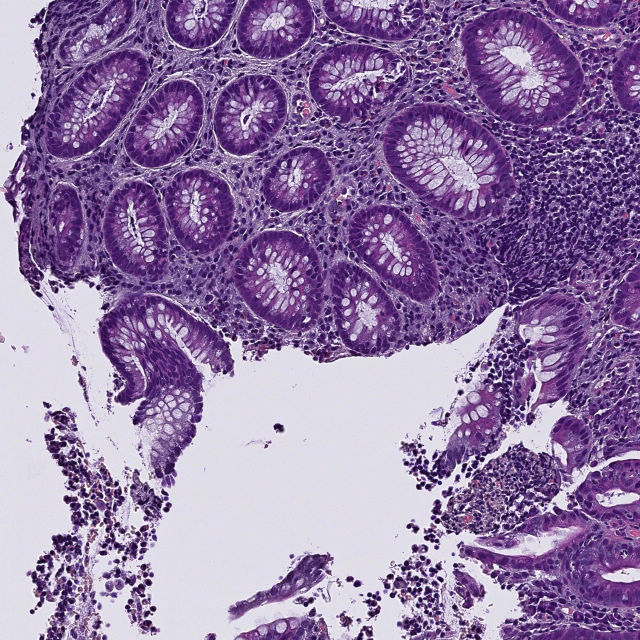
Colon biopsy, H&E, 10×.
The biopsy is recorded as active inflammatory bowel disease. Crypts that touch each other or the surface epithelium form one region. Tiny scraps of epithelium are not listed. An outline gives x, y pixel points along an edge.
Epithelium:
22,125 20,128 20,143 24,145 25,148 17,158 13,168 9,171 10,174 0,187 0,190 4,192 5,199 13,207 12,214 14,221 16,220 19,213 17,211 18,207 15,197 18,193 24,194 24,196 21,198 21,202 24,205 23,209 26,216 23,218 19,226 19,269 30,283 30,286 34,291 40,288 40,282 44,277 32,262 30,254 28,252 28,241 30,239 31,223 29,217 31,213 31,203 35,189 36,167 30,154 28,130 24,125
143,55 120,50 85,68 51,112 45,128 50,152 63,159 79,157 109,137 149,76
135,0 112,0 99,14 71,32 59,49 64,63 72,67 81,65 92,54 121,37 132,23
192,83 168,83 137,115 125,139 125,148 137,163 159,167 175,161 194,144 203,122 204,101
168,31 180,45 207,47 226,33 237,0 170,0 166,12
266,75 238,79 219,97 214,116 215,132 221,145 235,155 255,152 275,136 285,122 287,99 284,90
238,22 237,38 243,50 272,61 295,52 308,39 313,13 306,0 250,0
395,53 371,45 337,46 317,61 310,93 332,117 342,121 364,117 382,96 405,86 404,68
324,0 326,13 339,26 384,41 412,36 424,17 421,0
391,121 383,136 386,161 416,195 466,221 503,211 514,190 511,165 481,125 438,104 420,104
473,21 462,35 470,78 489,109 512,123 542,128 556,124 576,106 583,72 544,22 516,9 489,11
544,0 560,18 587,28 598,28 609,23 617,16 622,6 622,0
639,43 621,55 612,74 616,97 626,110 639,114
61,186 52,197 48,217 56,258 67,265 75,258 80,246 84,219 77,193 69,186
227,184 204,169 179,174 164,196 166,221 151,188 140,181 125,184 108,204 103,228 115,264 142,279 163,277 168,269 167,221 186,248 202,255 216,249 234,217
242,249 232,269 233,281 251,309 269,323 294,332 314,326 324,305 327,283 336,329 345,345 373,357 391,349 398,340 399,312 365,270 341,262 326,278 312,246 288,231 260,234
320,150 295,148 270,168 262,182 262,192 273,207 291,213 321,198 332,179 332,169
360,211 348,228 352,249 400,293 417,301 429,300 438,288 438,273 431,249 415,224 400,209 388,205
131,294 106,317 99,336 124,381 120,401 138,403 133,422 149,432 157,427 149,459 155,476 164,480 175,472 202,419 198,366 228,373 234,361 227,343 207,324 161,297
497,381 483,379 466,396 457,413 459,424 435,462 440,472 450,472 491,441 506,404 505,390
523,366 517,368 512,377 513,407 516,409 530,399 530,393 536,387 534,374 531,372 527,374
568,295 545,295 513,312 518,326 543,331 530,348 530,356 541,364 541,372 548,372 537,399 542,405 555,404 568,395 575,371 591,341 590,321 582,306
639,265 619,286 612,307 615,321 639,331
639,459 614,461 591,473 576,492 583,512 556,508 509,533 478,536 475,546 461,541 459,556 517,571 562,575 584,599 596,604 639,606 639,578 606,577 617,572 628,575 629,569 639,571 639,543 621,540 594,521 639,526; excluding 556,537 552,541 552,547 548,551 542,554 537,555 534,552 530,552 527,549 525,549 521,554 517,555 503,554 501,552 502,550 509,550 517,548 520,544 524,542 527,536 533,536 539,538 543,534 546,534 548,536
572,416 561,417 551,432 553,441 560,444 566,452 565,465 558,457 554,459 558,467 565,471 576,469 583,465 590,454 592,439 588,428 580,420
639,440 606,446 602,452 602,460 605,461 611,457 621,456 629,451 639,451
332,558 328,554 305,556 279,583 265,592 257,593 252,599 239,602 230,608 230,612 237,617 262,605 279,603 301,591 309,590 323,579 327,562
314,623 305,617 283,617 260,624 234,639 303,639
456,569 454,571 456,580 454,589 463,599 463,606 467,609 473,606 475,599 482,599 485,596 485,590 470,575
532,639 639,639 639,631 601,632 570,627 541,634
Epithelium makes up about 45% of the tissue, in 30 regions, 12 cut by the border.